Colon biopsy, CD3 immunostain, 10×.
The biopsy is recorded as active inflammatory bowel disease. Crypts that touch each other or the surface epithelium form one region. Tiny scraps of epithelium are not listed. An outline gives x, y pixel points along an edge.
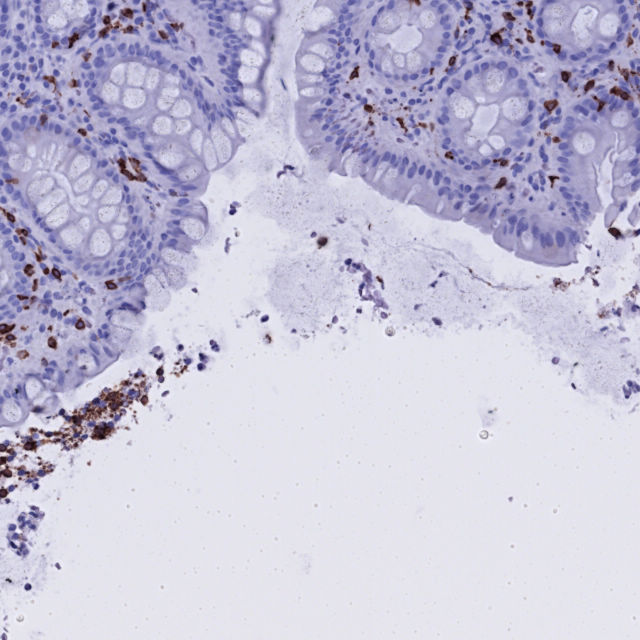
Epithelium:
285,0 165,0 202,45 209,85 140,39 107,41 80,59 77,76 90,111 135,144 163,181 158,222 111,161 70,127 24,112 0,129 7,195 73,270 111,298 86,333 32,367 0,377 0,429 55,412 65,394 132,350 152,302 187,285 194,249 213,230 200,198 212,175 248,143 251,123 268,116
11,0 0,0 0,46 8,36 8,31 12,22
34,31 46,48 69,51 94,30 104,0 31,0
315,0 313,11 326,18 301,30 293,58 294,131 311,161 433,219 463,222 517,259 543,267 574,264 598,214 615,228 639,191 639,106 627,90 601,90 573,104 552,139 546,202 511,203 491,174 525,148 536,128 537,102 524,73 504,59 472,65 440,97 431,146 401,145 351,105 350,71 362,60 377,81 394,88 431,79 454,45 452,10 444,0 387,0 370,15 368,0
540,2 535,15 536,37 563,64 597,64 627,45 632,30 627,0
0,212 0,324 22,321 31,308 35,270
Epithelium makes up about 55% of the tissue, in 6 regions, 6 cut by the border.